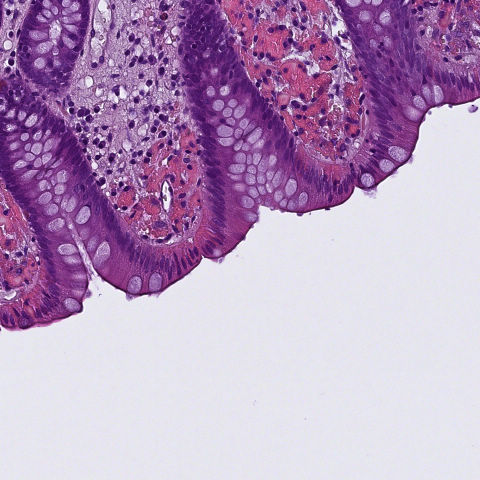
Colon biopsy, H&E, 10×.
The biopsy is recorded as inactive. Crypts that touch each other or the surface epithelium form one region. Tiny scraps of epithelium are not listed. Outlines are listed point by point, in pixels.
Epithelium makes up about 55% of the tissue, in 2 regions, 2 cut by the border.
Epithelium:
479,57 438,57 407,0 332,0 366,88 368,123 351,156 326,161 297,141 248,77 219,0 177,0 177,54 202,146 197,228 173,245 142,241 98,187 70,127 22,80 1,79 0,181 28,222 39,268 29,290 0,301 0,334 78,314 95,272 130,296 158,294 203,259 230,253 261,207 300,215 336,207 356,189 374,192 412,158 434,108 479,99
91,0 35,0 19,31 19,67 33,84 51,94 65,93 72,83 91,22